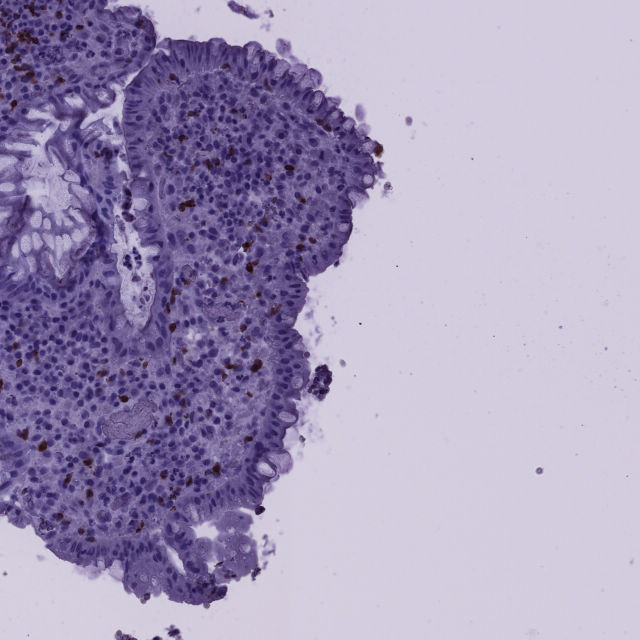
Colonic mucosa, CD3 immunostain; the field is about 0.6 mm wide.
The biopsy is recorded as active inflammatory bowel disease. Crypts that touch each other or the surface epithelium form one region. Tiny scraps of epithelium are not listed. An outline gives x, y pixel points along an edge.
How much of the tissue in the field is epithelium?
About 40%.
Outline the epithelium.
(93, 0) (100, 21) (134, 26) (141, 45) (120, 70) (25, 95) (0, 132) (0, 296) (56, 305) (93, 281) (113, 359) (165, 355) (173, 341) (176, 265) (149, 138) (158, 124) (157, 98) (190, 76) (221, 69) (258, 83) (330, 131) (348, 163) (325, 244) (301, 261) (286, 262) (278, 277) (281, 300) (269, 336) (270, 403) (235, 478) (213, 492) (186, 496) (157, 531) (85, 539) (8, 498) (25, 479) (32, 444) (0, 429) (0, 517) (26, 526) (47, 550) (91, 577) (109, 576) (143, 604) (165, 594) (207, 610) (227, 597) (233, 580) (259, 567) (256, 542) (248, 535) (253, 519) (246, 512) (262, 505) (292, 465) (300, 425) (296, 402) (310, 380) (310, 353) (296, 327) (309, 280) (339, 265) (353, 212) (376, 184) (385, 149) (365, 122) (356, 123) (325, 93) (320, 74) (294, 55) (278, 58) (255, 41) (234, 46) (219, 37) (170, 39) (156, 51) (155, 27) (139, 7); excluding (117, 209) (137, 234) (152, 282) (148, 304) (133, 303) (126, 297) (112, 229)